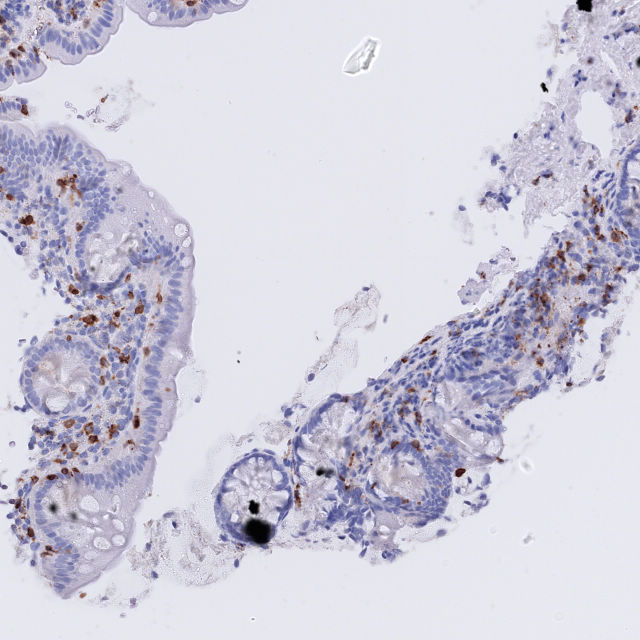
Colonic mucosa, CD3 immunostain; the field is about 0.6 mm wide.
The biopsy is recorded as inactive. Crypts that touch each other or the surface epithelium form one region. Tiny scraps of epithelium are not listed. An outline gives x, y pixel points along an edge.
Epithelium:
(249, 0) (97, 0) (76, 29) (44, 25) (0, 58) (0, 193) (24, 205) (38, 182) (57, 178) (80, 204) (75, 278) (87, 296) (105, 298) (139, 275) (161, 281) (156, 321) (143, 350) (138, 416) (122, 455) (91, 470) (52, 472) (33, 495) (33, 519) (44, 541) (41, 569) (62, 600) (117, 564) (131, 545) (142, 501) (152, 492) (156, 457) (179, 406) (176, 377) (193, 356) (194, 237) (188, 221) (144, 185) (130, 163) (108, 159) (66, 124) (34, 131) (21, 122) (30, 114) (28, 100) (0, 92) (14, 80) (41, 77) (47, 69) (42, 53) (76, 65) (100, 52) (118, 31) (125, 7) (151, 26) (184, 28) (237, 11)
(639, 138) (638, 142) (628, 152) (622, 162) (618, 190) (613, 201) (614, 217) (634, 242) (638, 244)
(57, 331) (25, 354) (19, 379) (29, 403) (50, 418) (86, 407) (98, 393) (104, 376) (104, 359) (87, 342) (61, 336)
(517, 381) (501, 366) (442, 371) (423, 411) (429, 446) (392, 440) (359, 483) (348, 474) (368, 396) (334, 393) (293, 439) (292, 475) (271, 451) (246, 454) (227, 469) (213, 497) (218, 525) (235, 541) (266, 549) (297, 513) (294, 538) (341, 527) (361, 555) (393, 563) (406, 554) (395, 541) (399, 530) (443, 520) (468, 471) (501, 461)
Epithelium makes up about 45% of the tissue, in 4 regions, 2 cut by the border.